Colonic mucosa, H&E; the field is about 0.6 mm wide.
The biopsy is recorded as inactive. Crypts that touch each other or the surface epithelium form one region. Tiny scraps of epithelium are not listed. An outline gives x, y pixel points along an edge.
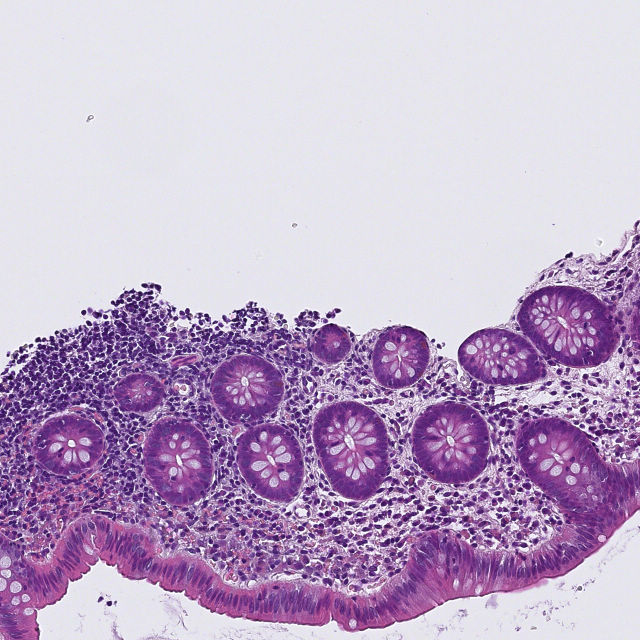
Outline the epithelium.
132,374 117,386 115,399 122,408 130,412 147,413 154,410 163,400 164,387 156,378 146,373
241,355 217,371 211,391 225,417 254,421 277,409 284,382 279,371 264,359
330,324 325,325 315,335 312,348 315,355 321,360 334,364 341,361 349,353 352,344 344,328
410,326 387,330 379,337 372,353 376,379 396,390 411,386 419,379 431,358 425,335
619,337 609,309 594,295 552,285 523,302 517,320 524,337 501,328 476,331 462,343 458,361 488,385 519,386 541,377 537,349 563,365 590,368 610,358
639,459 608,463 568,421 553,417 531,422 519,431 516,453 529,478 562,512 564,525 533,551 521,552 481,551 429,532 413,545 404,570 369,595 346,595 301,581 232,586 200,560 168,556 141,530 99,516 74,524 44,563 29,560 0,534 0,630 4,639 38,639 38,611 59,600 70,582 99,561 132,581 183,593 235,619 312,627 334,621 352,633 411,620 455,599 520,592 574,569 639,510
82,417 56,418 37,434 34,452 45,468 64,476 75,475 92,467 101,456 102,434
166,419 158,423 149,436 144,451 145,470 161,497 175,505 187,506 209,490 213,459 208,442 186,421
250,426 239,442 243,475 261,496 289,502 298,494 305,474 300,444 281,425
344,401 320,412 313,439 334,489 346,498 361,501 371,497 386,478 391,466 390,440 383,421 373,410 359,402
441,402 417,421 412,450 433,479 452,485 476,478 487,464 489,430 482,417 467,405
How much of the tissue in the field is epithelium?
About 40%.